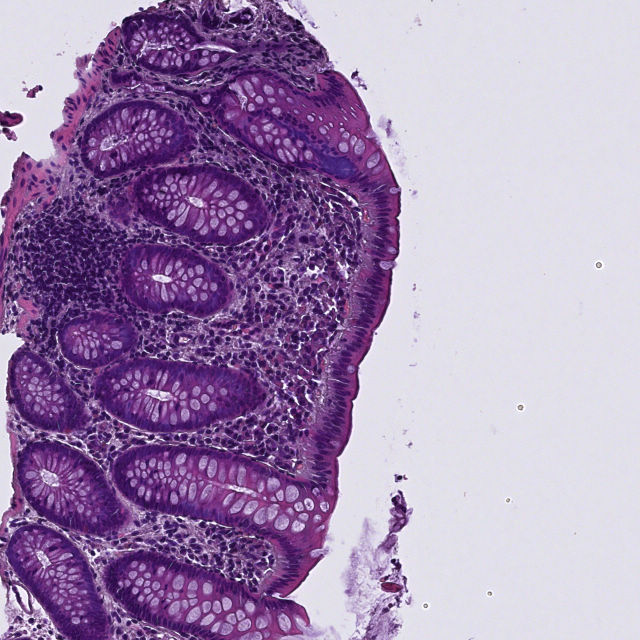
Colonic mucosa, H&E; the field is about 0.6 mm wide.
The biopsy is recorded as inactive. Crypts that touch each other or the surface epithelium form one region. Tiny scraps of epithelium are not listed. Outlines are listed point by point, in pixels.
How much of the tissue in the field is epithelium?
About 50%.
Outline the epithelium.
78,142 83,164 102,179 171,162 194,146 185,121 152,100 117,102 85,127
331,66 308,89 272,70 248,66 190,97 259,157 346,186 362,210 365,242 347,321 327,354 323,401 297,474 232,451 146,445 117,460 113,478 134,505 238,528 267,540 275,564 258,592 152,551 120,554 103,574 108,593 133,617 201,639 284,639 307,634 312,625 291,595 323,555 340,492 338,458 353,427 360,365 391,299 401,190 370,116 349,81
120,30 121,44 127,55 158,75 174,78 206,76 222,71 242,54 242,49 233,43 201,34 177,9 160,8 136,14
122,261 122,288 148,312 182,311 203,318 226,308 234,296 220,267 183,247 144,244 130,249
130,192 134,208 147,220 202,245 247,241 265,229 269,216 247,182 209,164 148,172
20,349 8,367 11,403 37,428 65,434 81,430 87,423 83,402 43,357
58,328 64,355 85,368 94,369 111,363 128,353 136,343 132,324 113,313 88,312 66,319
95,382 97,399 111,414 157,434 196,431 260,410 267,398 259,381 241,371 147,357 124,360
18,455 14,481 41,516 92,536 115,534 130,523 128,507 83,453 57,441 36,441
19,528 6,547 6,556 57,629 68,639 111,639 110,622 83,553 63,534 40,523